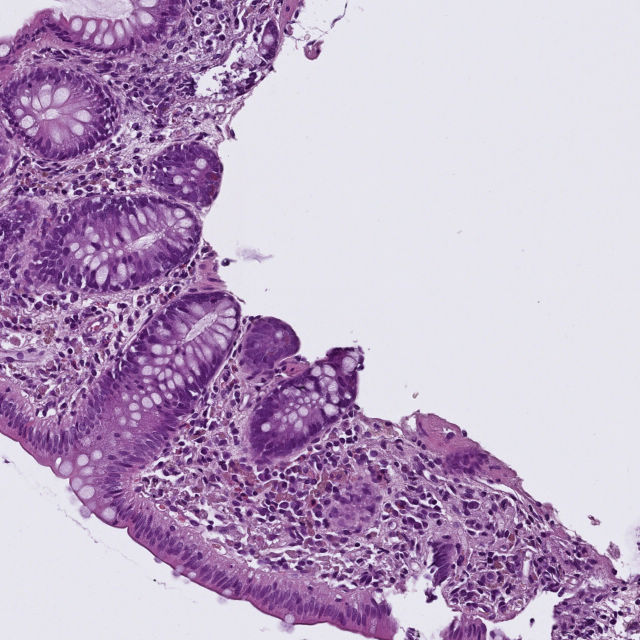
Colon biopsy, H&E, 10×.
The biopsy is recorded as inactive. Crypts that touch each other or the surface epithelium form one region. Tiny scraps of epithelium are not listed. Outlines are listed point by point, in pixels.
Epithelium:
184,0 125,0 128,14 114,18 47,9 0,39 0,109 19,144 64,162 94,151 113,127 113,102 98,81 60,65 19,67 26,52 53,45 120,59 151,53 181,17
274,21 267,22 260,33 258,49 254,60 262,68 267,67 273,62 282,41 281,30
35,202 17,198 0,206 0,264 36,229 42,213
218,156 197,143 158,154 150,173 169,199 100,194 65,204 21,262 21,279 41,290 93,296 161,279 199,246 202,224 188,205 201,209 217,197 224,170
0,378 0,432 67,479 89,513 124,529 181,576 250,603 288,627 327,624 370,639 397,633 392,605 380,589 345,592 240,562 134,489 239,336 242,309 230,293 206,286 159,312 67,415 37,417 19,388
275,317 262,317 246,334 241,359 244,371 258,374 299,350 301,343 295,331
356,349 337,347 269,392 246,429 256,462 299,452 342,417 359,391 364,360
443,449 445,467 455,476 474,480 495,480 504,474 504,464 473,442 451,444
433,538 427,542 429,560 427,567 433,581 442,584 449,578 455,549 448,538
442,632 443,639 513,639 469,615 455,618
Epithelium makes up about 40% of the tissue, in 10 regions, 4 cut by the border.